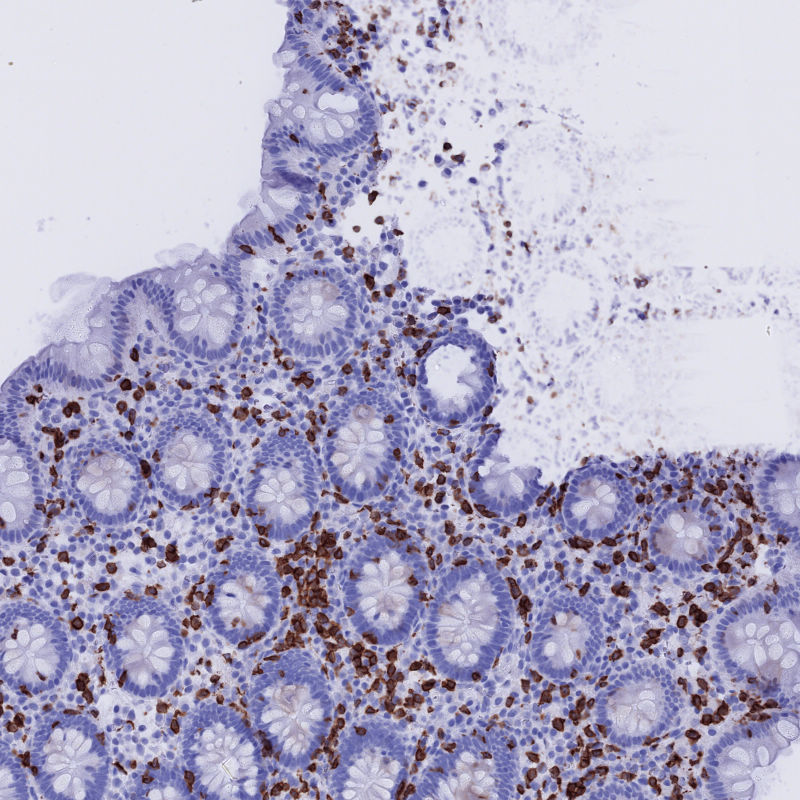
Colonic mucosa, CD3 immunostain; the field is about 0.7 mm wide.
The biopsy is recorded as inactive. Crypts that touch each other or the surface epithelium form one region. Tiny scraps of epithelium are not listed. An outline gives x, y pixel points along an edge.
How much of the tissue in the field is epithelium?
About 45%.
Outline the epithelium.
322,0 284,3 284,35 273,56 283,70 282,87 265,109 260,201 232,228 221,250 109,280 87,308 79,338 50,342 0,386 0,542 23,545 47,514 45,473 31,435 39,398 87,396 112,385 126,369 146,316 187,356 209,363 227,360 247,331 256,262 285,250 313,215 317,182 299,170 298,159 304,156 333,170 341,157 380,131 382,117 371,94 342,76 319,45
306,266 276,283 269,298 270,316 279,337 294,353 328,359 346,350 357,333 361,303 341,270
475,331 450,332 429,345 419,361 419,403 432,421 445,427 458,427 476,416 495,390 494,349; excluding 439,350 446,352 450,348 452,351 468,354 469,368 457,376 457,383 467,389 460,401 444,398 429,385 427,363
93,437 79,445 69,468 71,491 92,520 105,526 126,524 144,495 143,468 139,458 118,439 109,435
175,411 156,432 152,445 154,474 169,502 195,508 216,496 225,479 230,454 223,437 206,417 195,411
289,428 271,433 261,444 248,475 246,508 256,530 273,542 287,542 311,523 318,503 318,477 309,444
372,389 356,391 333,409 324,439 335,490 355,502 381,495 407,442 404,414
497,430 476,453 470,469 469,493 483,513 511,517 522,514 538,501 544,491 543,475 534,466 511,467 509,458 499,449 505,433
593,465 570,479 562,513 573,532 587,541 603,542 631,521 636,495 623,473 606,465
698,497 682,497 667,504 653,517 648,532 654,564 683,578 705,572 721,553 726,538 723,516 709,501
799,453 770,455 756,478 762,519 788,564 713,628 719,669 770,711 736,721 708,748 701,777 709,799 756,799 755,773 799,741
18,601 0,610 0,677 14,691 39,695 63,684 72,648 63,622 34,602
128,591 105,625 107,667 123,692 153,700 182,675 187,633 176,612 162,600 143,591
250,550 232,553 210,578 205,600 214,630 242,648 271,631 281,602 281,584 274,566
379,532 367,539 350,562 342,585 343,600 363,640 376,647 393,647 409,638 428,598 429,565 412,541
486,560 461,564 442,578 424,625 433,662 444,676 458,682 483,677 504,652 514,629 513,589
577,594 549,600 535,627 531,642 533,660 538,669 554,679 570,679 592,671 593,661 604,645 604,628 598,610 590,600
104,734 85,715 65,709 38,725 28,770 0,745 0,799 29,799 30,772 47,799 102,799 111,765
314,657 289,650 267,658 250,691 248,716 221,702 199,708 184,727 178,759 149,764 127,799 263,799 270,759 290,771 311,766 327,744 335,709
390,724 366,722 353,728 332,762 331,790 335,799 400,798 409,775 409,755
516,740 507,730 495,727 473,729 454,739 424,771 408,799 512,799 520,763
662,662 646,659 630,665 594,699 595,729 612,746 623,750 649,746 690,715 690,696
585,799 655,799 637,787 618,784 601,788